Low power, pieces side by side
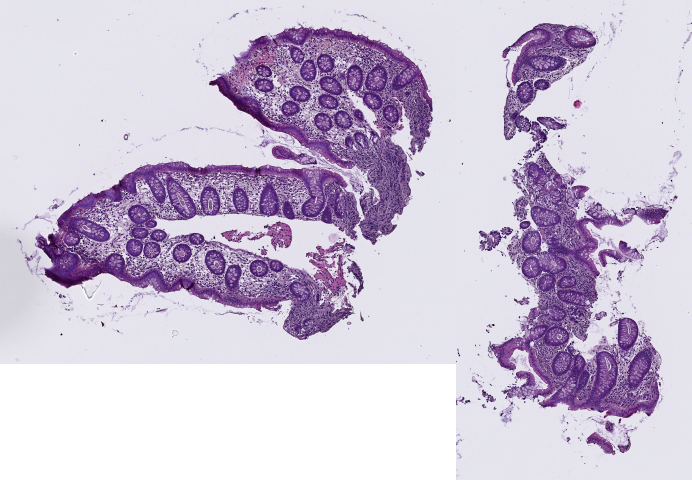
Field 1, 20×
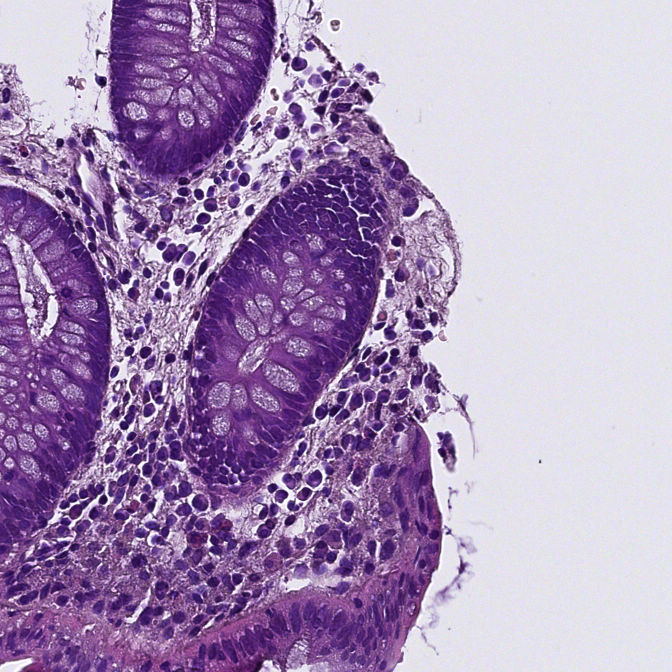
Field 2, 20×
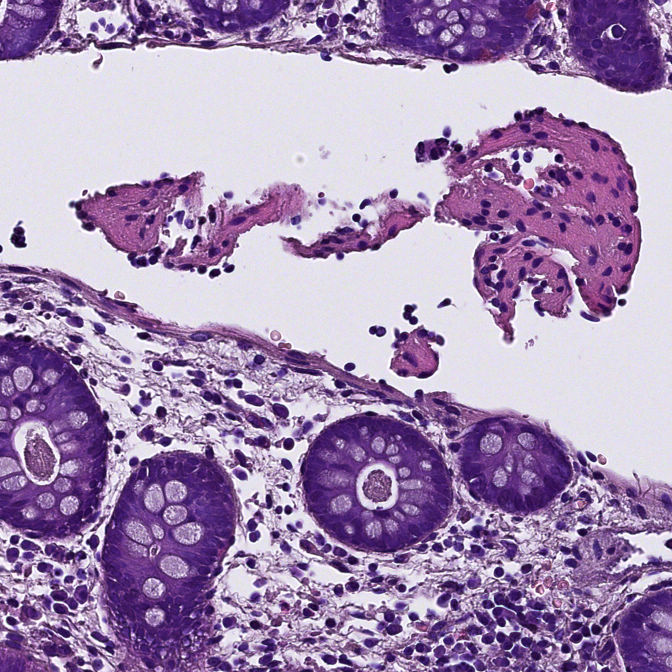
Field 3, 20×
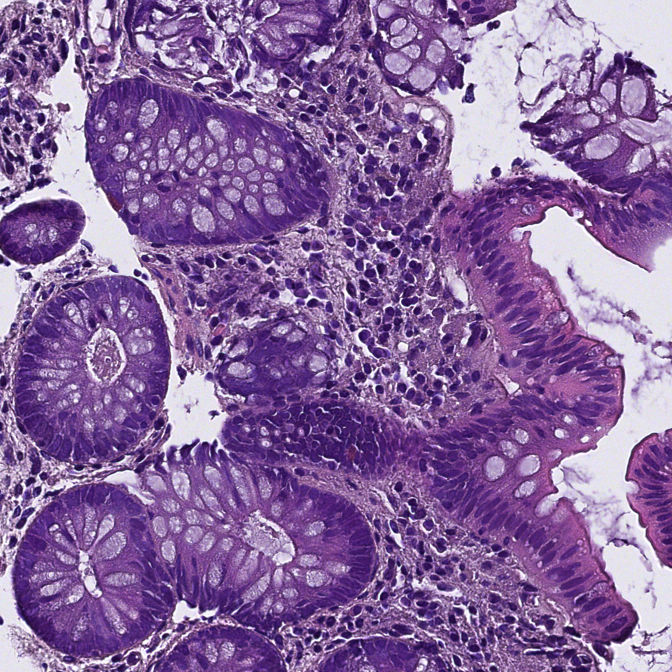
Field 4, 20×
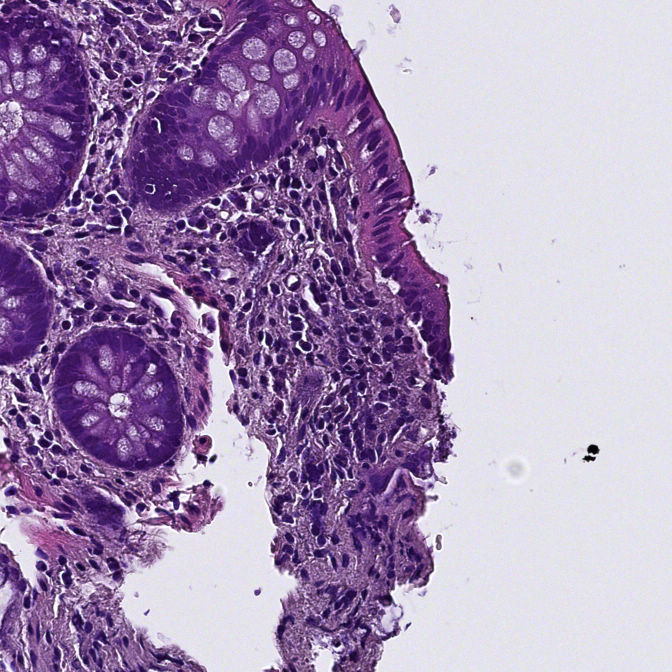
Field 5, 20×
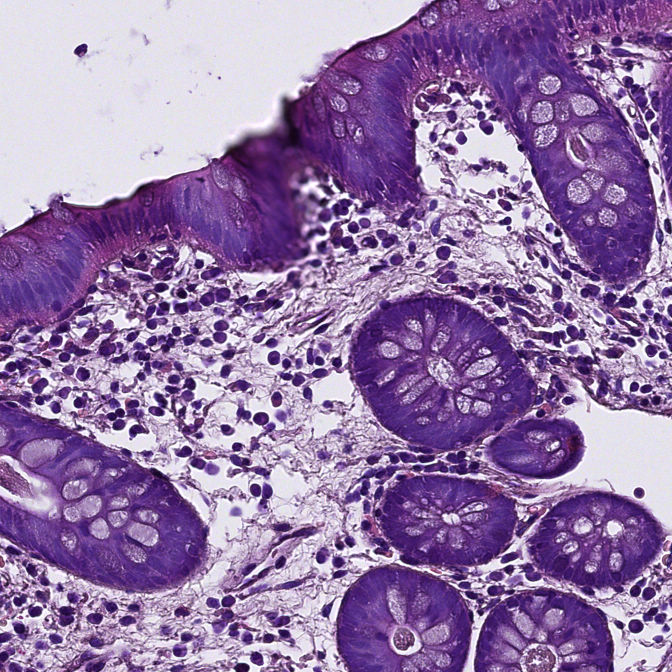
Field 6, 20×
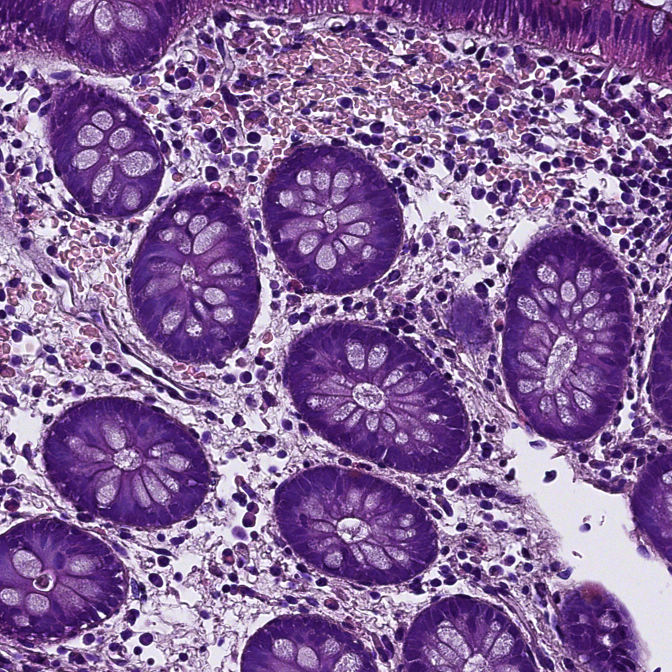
Endoscopic colon biopsy, H&E.
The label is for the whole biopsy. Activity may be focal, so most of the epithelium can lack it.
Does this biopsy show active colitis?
Inactive: the epithelium is free of neutrophils.